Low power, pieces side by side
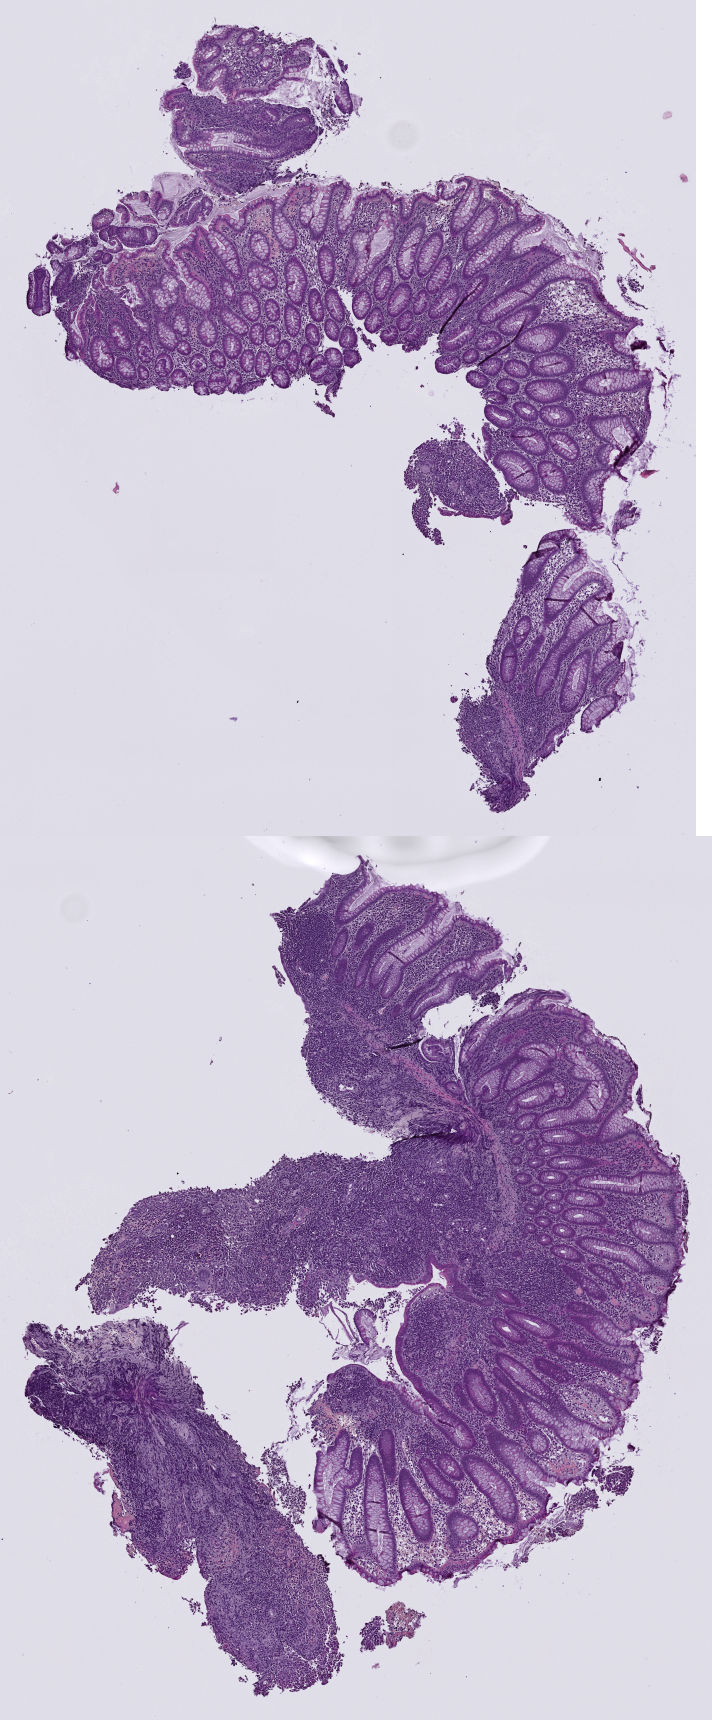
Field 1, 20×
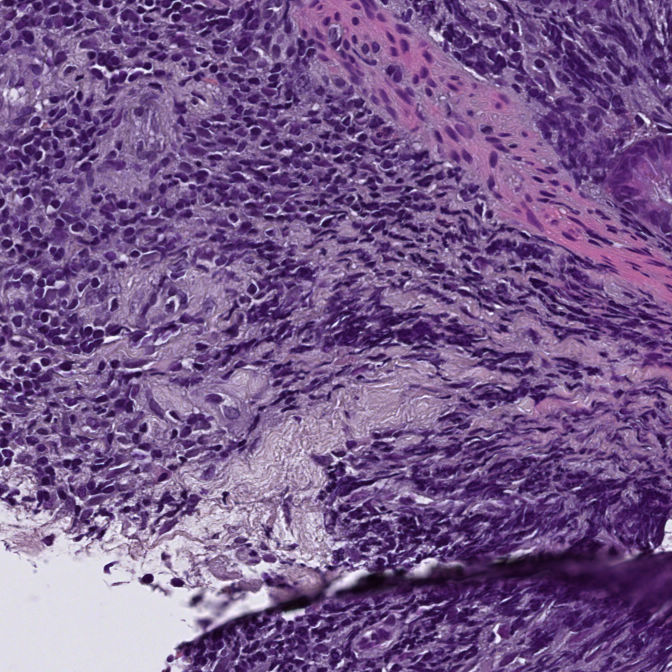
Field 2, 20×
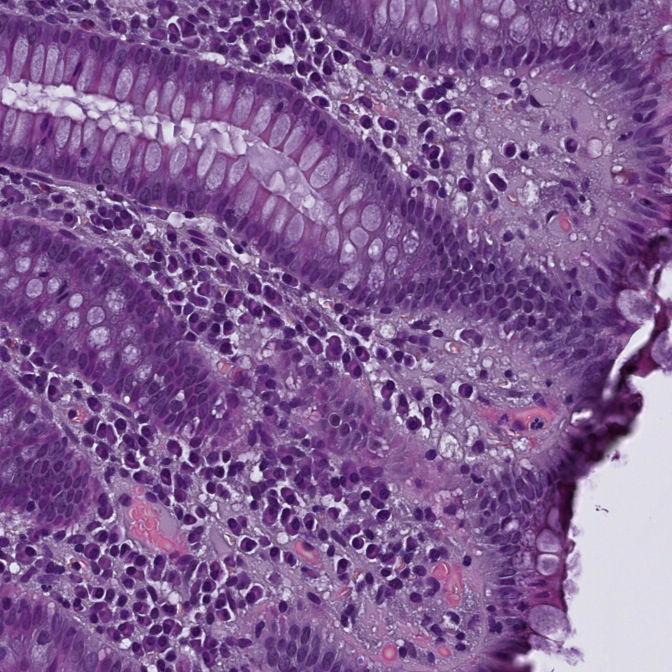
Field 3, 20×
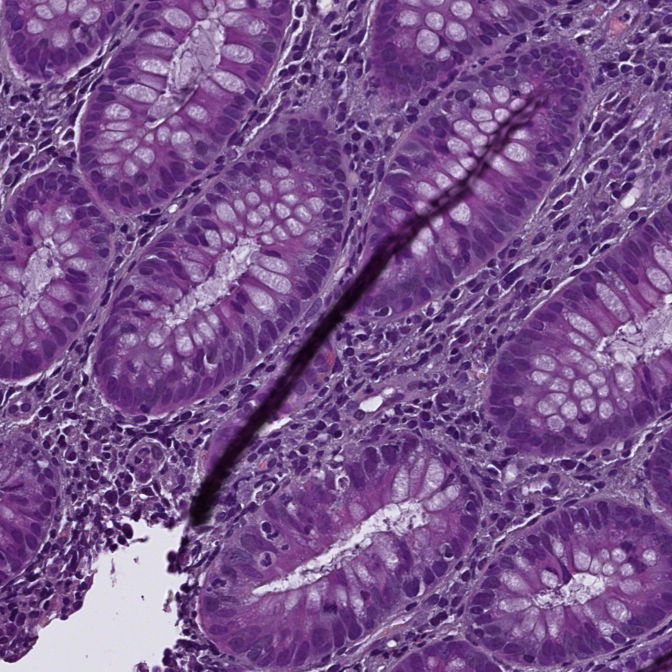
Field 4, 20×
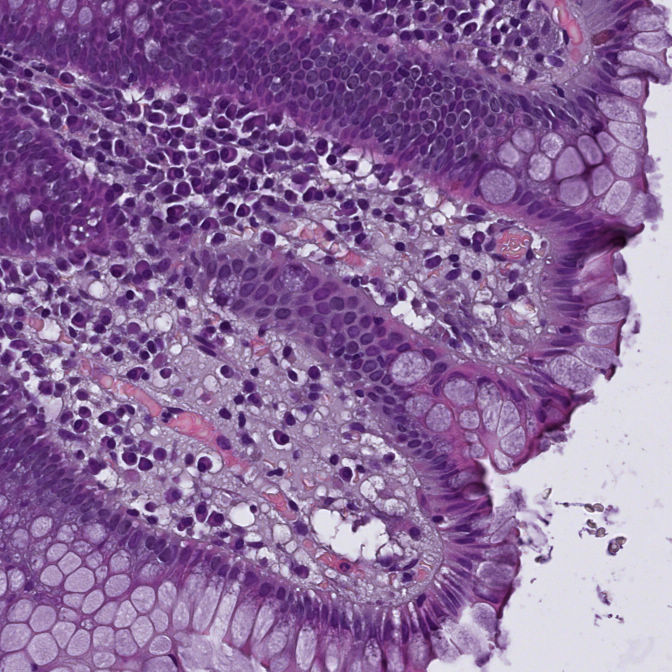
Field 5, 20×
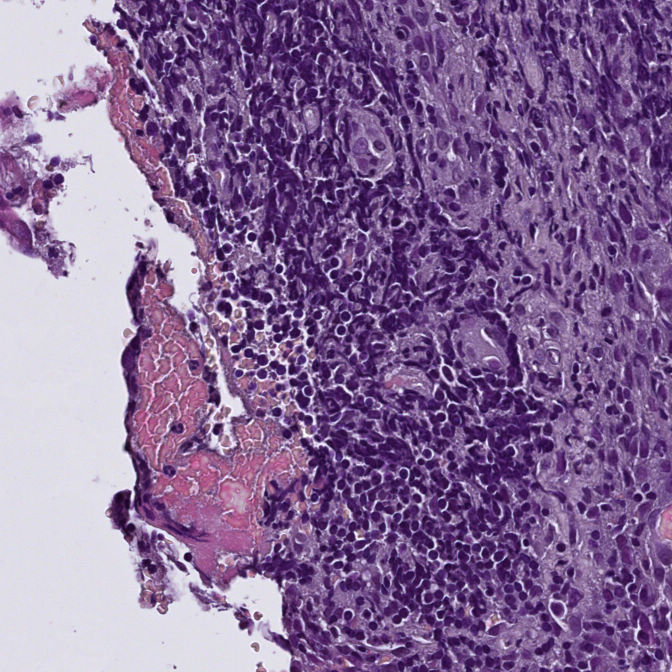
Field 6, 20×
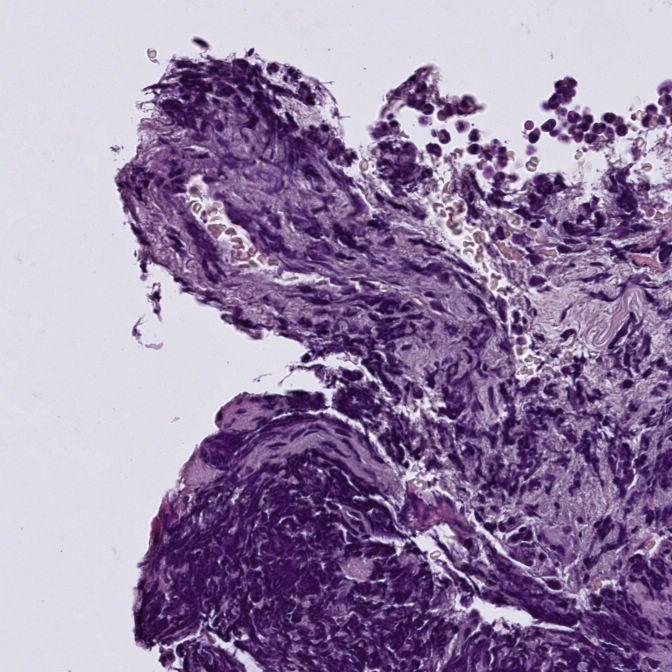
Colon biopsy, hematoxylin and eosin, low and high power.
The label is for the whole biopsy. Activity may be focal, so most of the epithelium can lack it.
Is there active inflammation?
Active colitis: neutrophils are present within the epithelium.